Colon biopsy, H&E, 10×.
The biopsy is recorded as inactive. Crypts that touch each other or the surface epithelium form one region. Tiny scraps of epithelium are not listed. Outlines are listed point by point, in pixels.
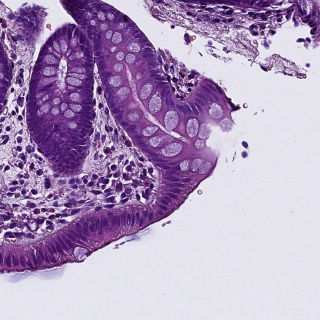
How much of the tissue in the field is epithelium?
About 55%.
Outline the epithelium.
(0, 39) (0, 115) (7, 103) (9, 88) (14, 74) (4, 45)
(101, 0) (60, 0) (75, 22) (57, 29) (38, 54) (27, 129) (55, 172) (78, 173) (91, 146) (97, 71) (111, 113) (155, 166) (158, 187) (145, 202) (88, 213) (39, 240) (1, 241) (0, 274) (74, 263) (174, 213) (216, 167) (207, 141) (210, 127) (232, 113) (225, 90) (205, 79) (189, 97) (178, 97) (146, 35)
(35, 4) (22, 8) (19, 11) (18, 16) (21, 35) (30, 44) (35, 41) (36, 35) (43, 30) (44, 21) (47, 16) (46, 9)
(175, 0) (203, 6) (229, 5) (256, 10) (273, 9) (279, 15) (299, 18) (307, 23) (312, 42) (319, 43) (319, 3) (316, 0)